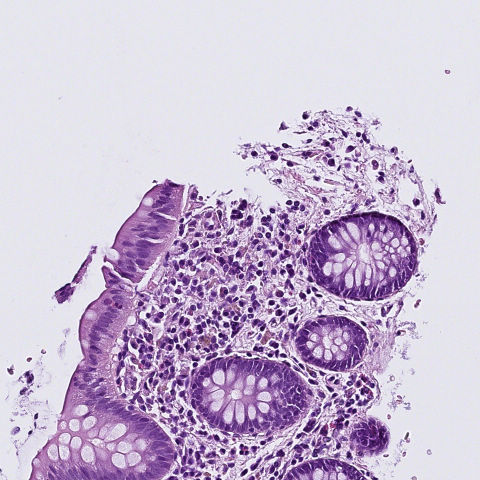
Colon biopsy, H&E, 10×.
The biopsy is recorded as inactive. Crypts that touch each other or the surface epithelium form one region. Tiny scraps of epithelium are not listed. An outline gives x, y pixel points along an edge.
Epithelium:
(183, 185) (153, 187) (115, 237) (116, 254) (102, 268) (104, 289) (79, 322) (82, 358) (57, 431) (34, 458) (29, 479) (160, 479) (172, 466) (169, 436) (118, 394) (112, 356) (138, 284) (172, 240)
(396, 217) (377, 211) (350, 214) (316, 232) (308, 254) (316, 282) (352, 301) (380, 301) (401, 291) (416, 273) (420, 252) (412, 232)
(190, 386) (198, 413) (212, 427) (237, 435) (289, 428) (307, 414) (313, 398) (286, 365) (240, 356) (206, 364)
(309, 321) (296, 340) (296, 349) (306, 362) (341, 373) (363, 360) (368, 339) (357, 323) (344, 316) (326, 316)
(285, 478) (285, 479) (367, 479) (351, 465) (335, 458) (320, 458) (315, 460) (310, 460) (295, 467)
(365, 418) (349, 435) (348, 442) (359, 455) (371, 457) (385, 449) (389, 433) (387, 428) (374, 418)
Epithelium makes up about 35% of the tissue, in 6 regions, 2 cut by the border.